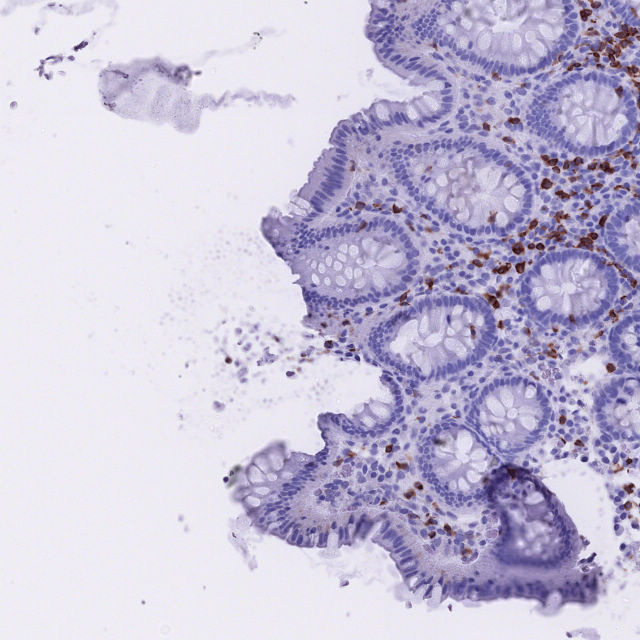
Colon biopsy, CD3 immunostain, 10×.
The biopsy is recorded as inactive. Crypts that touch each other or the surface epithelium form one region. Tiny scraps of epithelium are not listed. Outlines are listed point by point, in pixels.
Epithelium:
571,0 369,0 364,33 377,60 422,91 377,99 341,120 288,213 274,209 263,219 262,233 298,276 308,312 379,303 407,290 420,270 413,237 394,219 327,219 363,162 475,238 508,235 530,215 532,184 503,151 471,136 421,134 456,103 454,83 425,52 448,52 496,79 534,74 573,45 580,24
597,71 572,73 534,94 523,114 529,133 588,158 626,143 638,124 633,94 615,76
608,0 613,12 620,20 627,25 639,29 639,0
606,260 576,248 550,252 524,276 520,301 545,325 582,329 599,320 618,294 617,275
620,208 611,217 605,228 604,239 618,260 639,274 639,202
229,481 234,499 259,533 300,549 338,551 375,544 394,563 403,589 434,607 448,598 468,606 520,599 534,601 546,617 566,605 591,606 602,591 597,570 578,570 579,534 560,501 528,470 509,461 539,441 552,414 542,386 522,375 498,377 485,385 463,421 437,422 415,448 416,467 440,503 464,515 490,509 498,517 493,541 469,567 440,563 386,512 325,514 312,501 342,438 372,440 399,420 405,398 385,373 379,383 388,392 387,399 371,398 350,413 329,411 318,416 323,441 312,454 290,449 284,442 271,443
496,318 480,298 429,296 374,324 366,345 384,366 421,383 439,382 485,357 497,334
639,311 619,322 608,339 611,358 630,375 603,383 593,396 592,410 597,426 622,442 639,440
Epithelium makes up about 55% of the tissue, in 8 regions, 5 cut by the border.